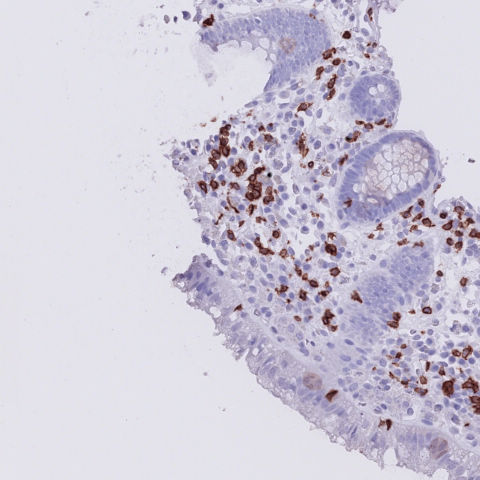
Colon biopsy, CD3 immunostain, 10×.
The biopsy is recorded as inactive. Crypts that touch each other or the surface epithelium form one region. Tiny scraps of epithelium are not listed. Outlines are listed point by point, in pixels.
Epithelium makes up about 35% of the tissue, in 5 regions, 1 cut by the border.
Epithelium:
317,9 273,6 223,19 200,30 199,42 213,53 232,45 263,51 271,65 266,87 282,87 332,51 332,32
395,79 382,73 360,78 347,94 351,116 365,122 380,122 394,116 402,100 401,88
434,146 414,131 398,130 360,150 335,193 335,213 342,228 384,222 427,192 439,171
427,244 417,243 393,253 355,286 343,314 341,333 351,338 361,351 370,351 416,302 426,297 434,266 432,250
172,279 189,305 210,317 218,334 224,336 225,348 237,360 243,358 248,370 274,397 330,441 340,441 348,451 357,451 379,466 386,464 384,456 392,449 398,468 428,478 443,469 447,479 479,479 479,453 464,451 433,427 398,424 363,412 323,371 281,349 247,310 234,286 196,260